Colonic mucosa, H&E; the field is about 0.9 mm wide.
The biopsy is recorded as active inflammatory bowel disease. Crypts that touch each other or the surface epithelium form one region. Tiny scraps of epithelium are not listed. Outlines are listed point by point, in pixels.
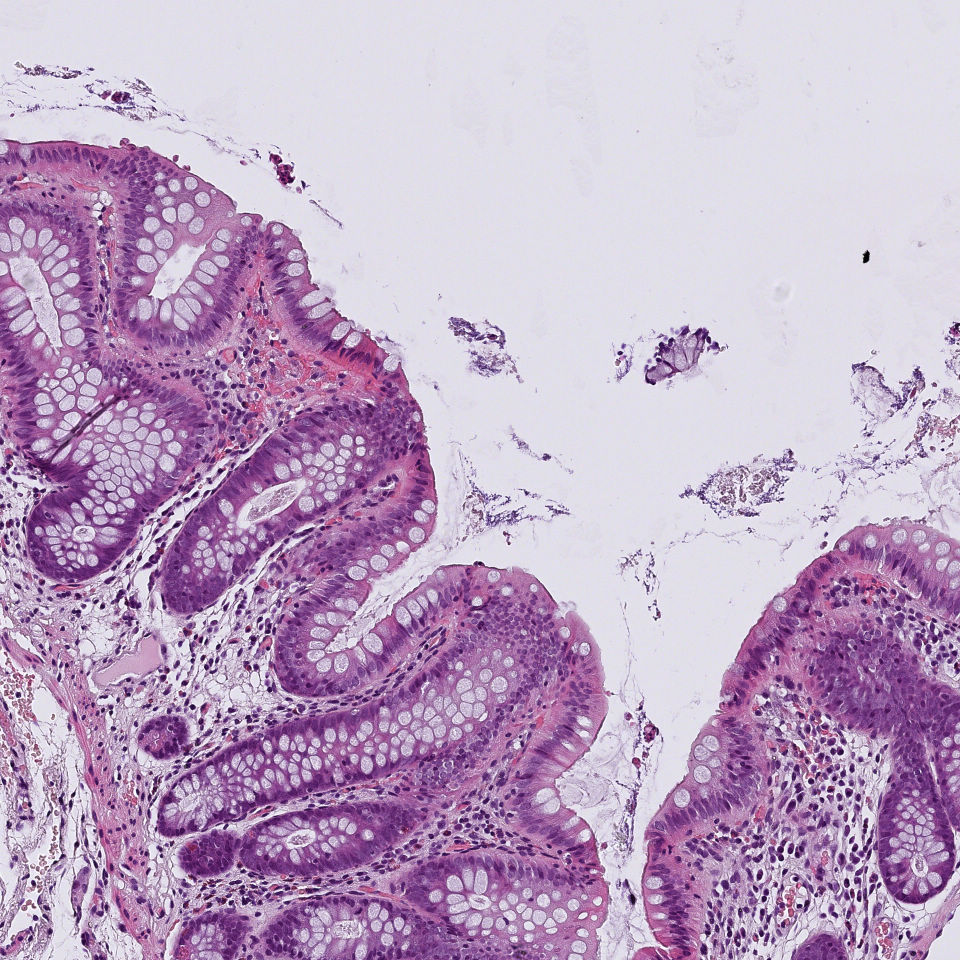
Epithelium makes up about 55% of the tissue, in 7 regions, 5 cut by the border.
Epithelium:
25,194 0,200 0,392 26,457 65,486 32,512 28,554 51,579 84,581 132,543 215,429 193,392 105,342 84,212; excluding 13,259 25,255 38,265 47,283 48,292 58,315 59,346 53,343 40,325 26,290 14,277 12,272
0,138 0,174 71,177 111,198 114,313 147,355 216,346 260,273 295,345 358,380 274,434 194,511 162,564 169,607 201,611 286,536 400,470 403,487 388,505 307,557 317,580 283,618 274,670 300,697 356,692 400,664 431,628 455,621 449,644 399,689 266,730 179,778 159,803 157,828 169,838 204,833 180,850 180,867 209,878 236,862 286,877 364,866 466,783 515,717 542,698 548,720 511,781 515,825 566,852 569,867 475,851 429,860 400,884 432,923 391,898 322,897 275,917 263,951 270,959 599,959 610,886 594,832 558,787 595,742 608,708 587,625 562,614 519,568 451,564 355,645 331,649 374,581 425,545 437,523 427,429 402,366 312,280 300,239 280,221 238,212 222,191 147,146; excluding 422,774 422,780 416,790 402,799 343,803 316,809 291,811 265,820 243,834 220,831 205,833 217,823 239,820 257,808 285,803 309,793 374,781 404,769 418,769; excluding 202,247 203,253 194,264 181,288 164,298 155,297 152,291 157,283 156,277 165,262 184,245
701,330 691,334 684,332 679,338 672,339 661,346 657,357 657,365 659,367 658,371 663,376 671,377 684,369 688,369 703,352 707,340
958,541 915,524 857,527 767,606 723,680 717,713 694,744 708,756 692,757 645,830 641,896 656,944 631,959 697,959 700,909 679,843 714,820 738,818 768,787 770,767 751,704 760,687 789,671 836,720 885,743 891,773 878,817 877,863 889,893 916,906 946,888 957,859 952,829 959,832 959,693 933,681 895,635 826,609 820,594 844,572 880,572 932,613 959,623
178,715 165,714 150,720 137,737 139,748 159,761 182,754 187,747 190,733 185,720
246,920 223,910 191,921 176,938 172,959 234,959 249,929
849,959 842,941 828,932 822,932 808,939 793,959